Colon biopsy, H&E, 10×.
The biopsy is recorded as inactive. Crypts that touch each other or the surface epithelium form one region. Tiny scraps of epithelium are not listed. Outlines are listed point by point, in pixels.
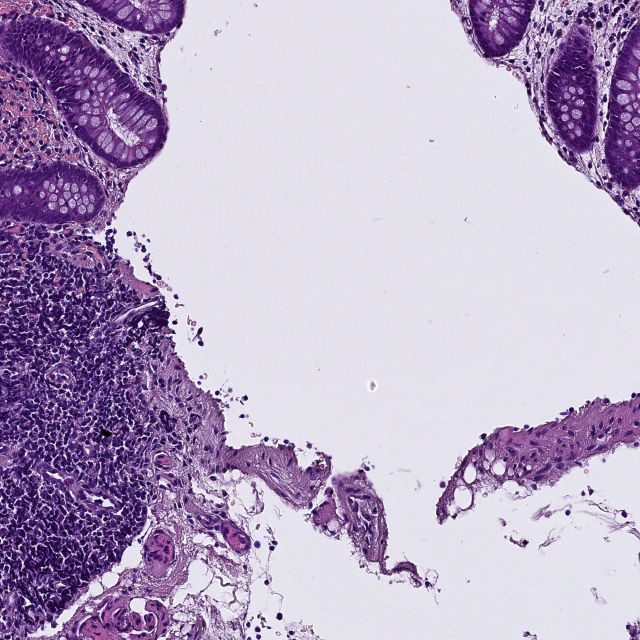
Epithelium:
0,27 1,55 41,80 75,135 98,157 125,171 160,153 168,133 164,110 87,38 31,14
73,0 105,20 147,35 161,35 180,26 186,12 186,0
483,52 492,58 511,52 527,30 536,0 468,0 471,26
587,17 575,22 559,47 546,83 546,104 555,130 580,154 591,148 598,124 598,77 592,23
639,19 623,44 611,79 604,147 611,176 631,190 639,186
103,187 87,170 67,161 35,169 0,168 0,220 83,224 102,211
Epithelium makes up about 20% of the tissue, in 6 regions, 5 cut by the border.